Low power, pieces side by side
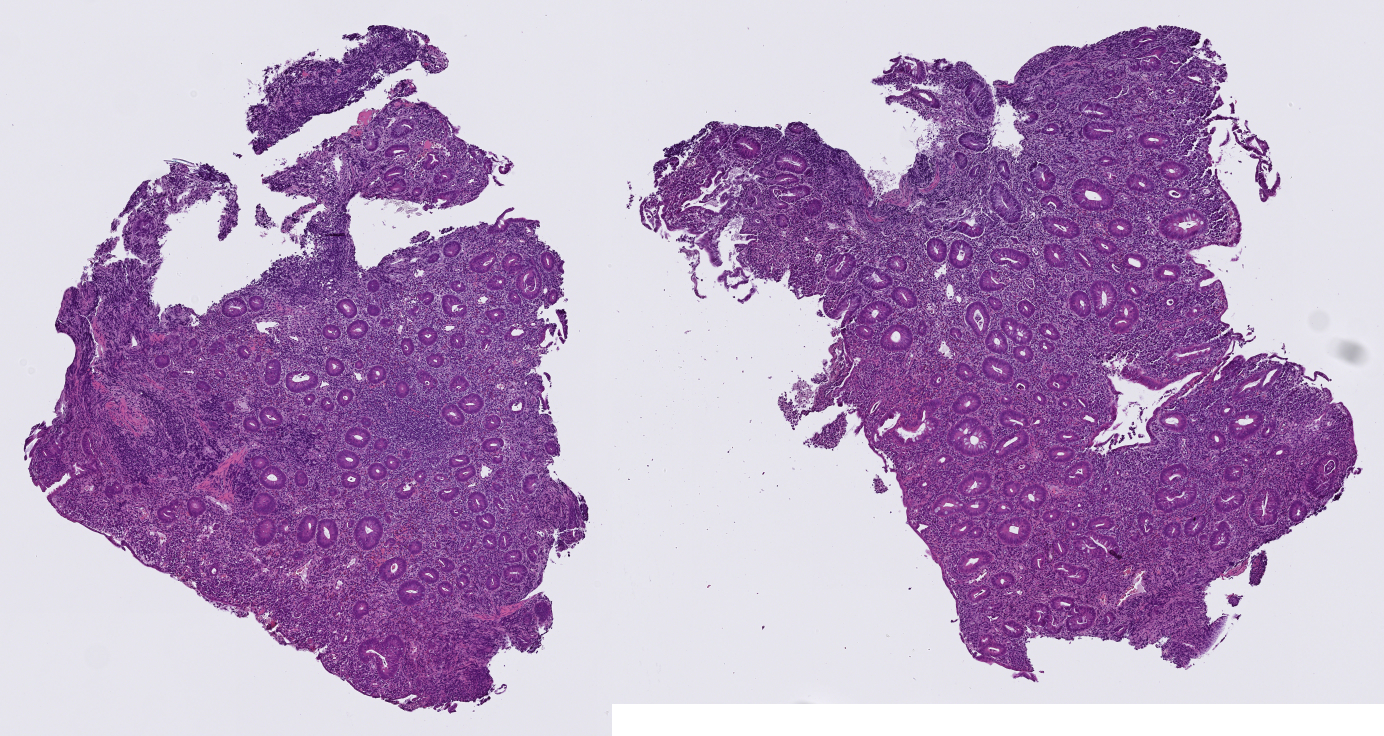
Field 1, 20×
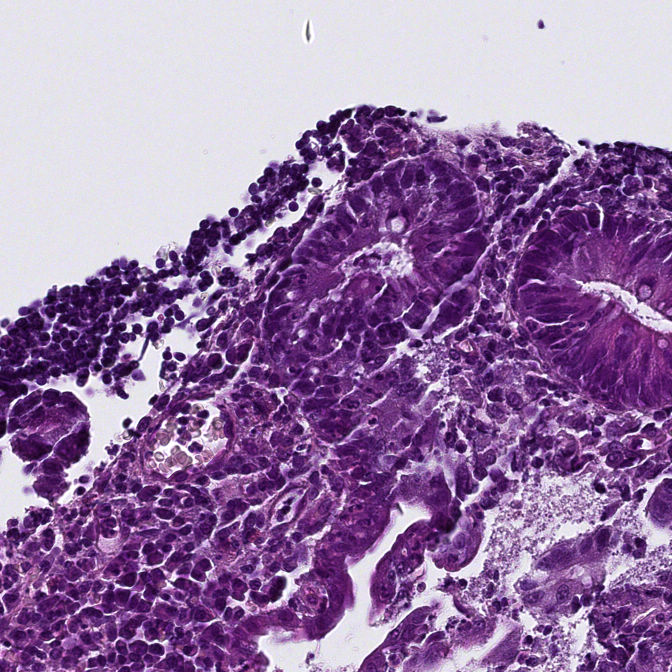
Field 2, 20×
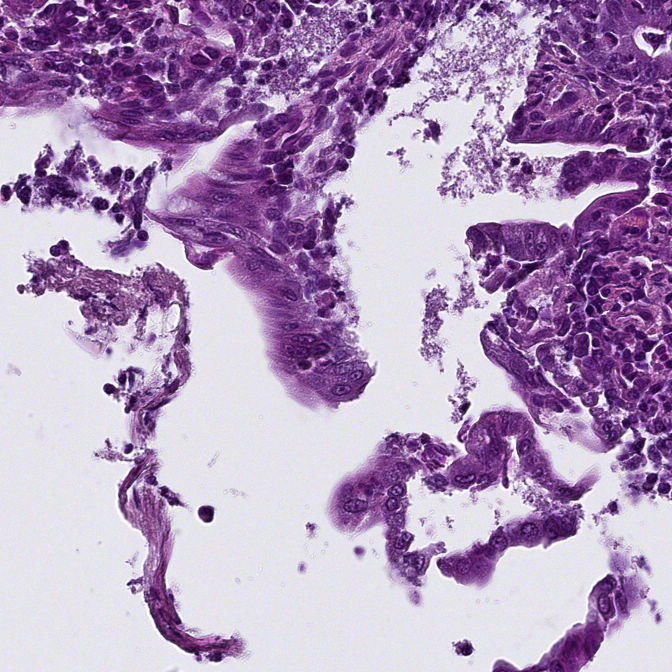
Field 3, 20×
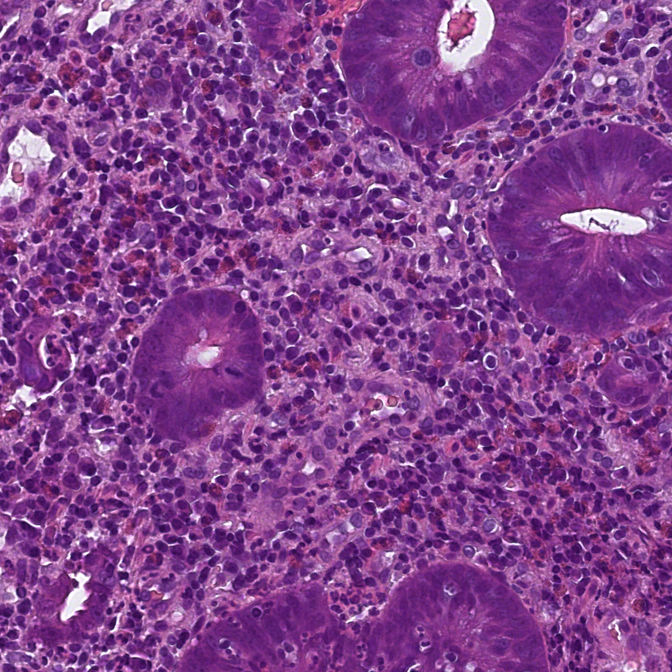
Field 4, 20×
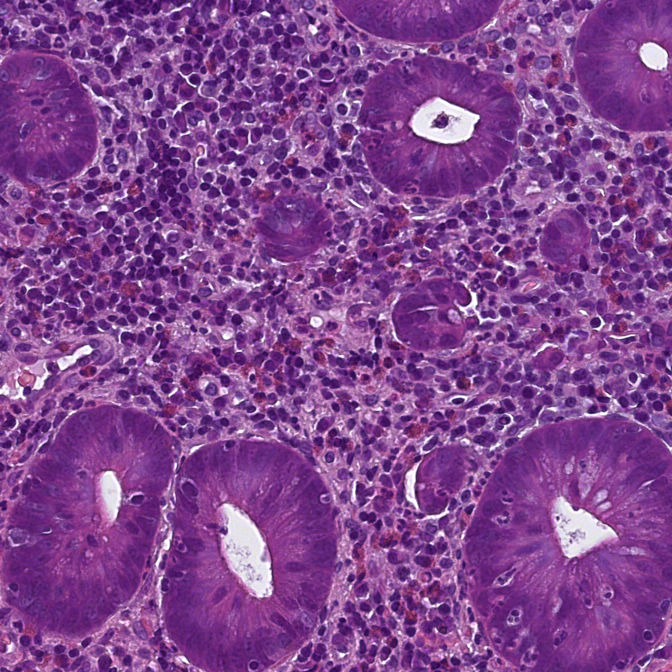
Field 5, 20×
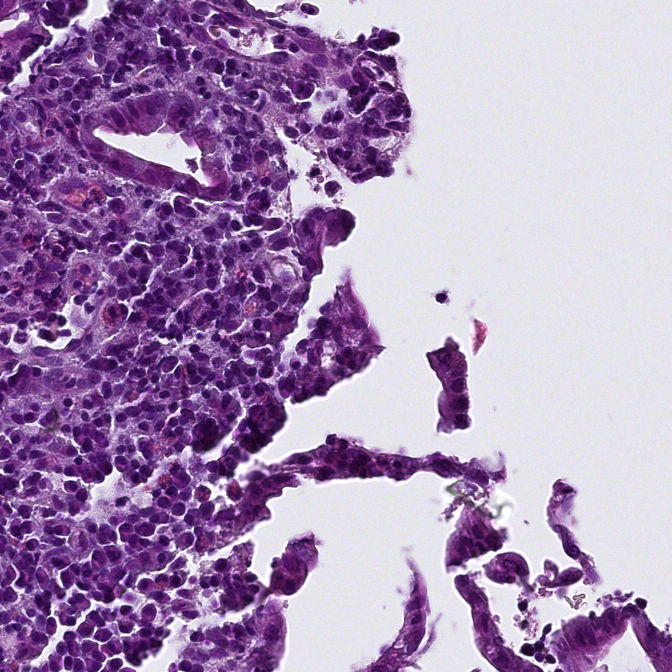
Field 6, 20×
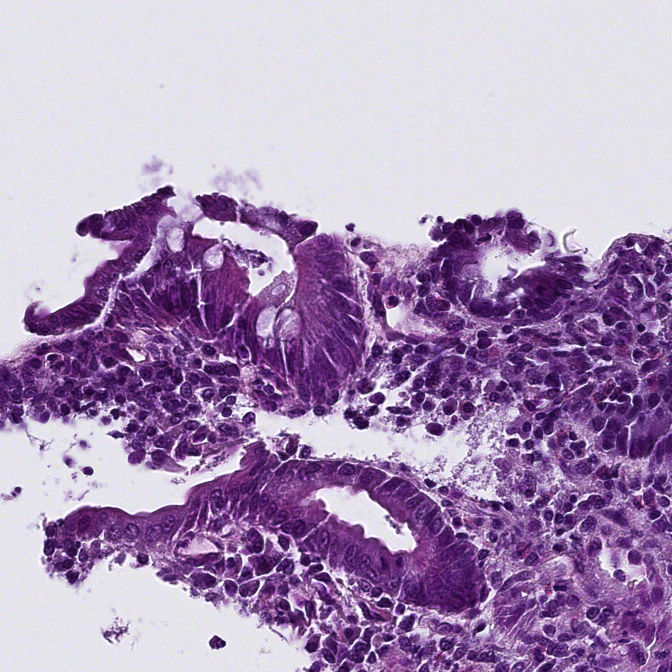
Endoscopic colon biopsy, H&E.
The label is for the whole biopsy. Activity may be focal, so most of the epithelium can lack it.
Active colitis: neutrophils are present within the epithelium.